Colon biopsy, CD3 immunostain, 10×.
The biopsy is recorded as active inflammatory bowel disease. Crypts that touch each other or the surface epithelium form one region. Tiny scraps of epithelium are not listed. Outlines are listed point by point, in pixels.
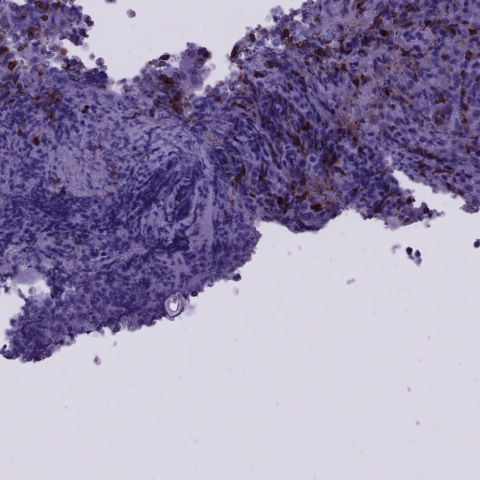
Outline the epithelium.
There is no epithelium in this field.